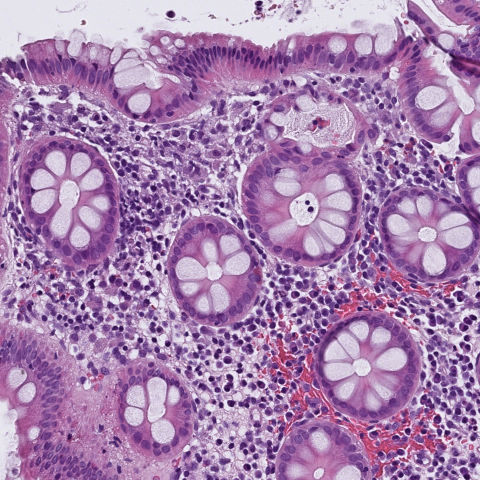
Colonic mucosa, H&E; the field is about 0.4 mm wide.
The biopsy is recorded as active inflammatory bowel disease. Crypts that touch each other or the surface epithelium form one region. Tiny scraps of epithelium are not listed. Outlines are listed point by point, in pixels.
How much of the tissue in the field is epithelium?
About 50%.
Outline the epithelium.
478,2 430,0 454,26 466,28 463,34 443,29 409,1 406,16 416,28 407,34 397,22 397,36 384,51 378,33 342,31 297,33 270,46 230,34 160,31 143,53 122,48 117,58 98,42 83,42 76,52 66,39 24,46 0,61 0,283 9,254 3,225 10,152 5,121 23,87 70,85 131,118 161,123 197,111 228,81 308,72 364,75 397,69 398,93 415,130 441,144 453,139 457,123 458,151 472,157 457,173 459,200 420,187 393,195 380,216 381,240 394,266 413,279 434,283 458,275 479,249; excluding 438,53 448,57 446,62 447,66 457,78 457,81 467,95 473,100 474,108 470,113 466,114 460,107 459,101 454,95 453,88 448,84 448,77 442,74 433,65 434,58
326,88 289,94 269,107 255,126 256,159 241,194 248,225 265,248 310,266 349,248 362,205 355,159 381,131 376,115; excluding 312,194 317,201 318,207 315,208 311,205 308,199 306,199 304,203 307,206 307,212 310,214 315,213 316,216 310,223 300,225 294,220 291,214 291,204 303,194; excluding 276,118 302,113 303,108 300,100 307,98 316,105 331,104 335,107 345,107 351,115 350,123 343,133 339,133 331,128 330,121 321,116 316,117 308,125 308,130 314,134 321,131 328,132 326,136 328,143 325,146 319,146 308,141 302,143 287,137 285,126 277,122
46,139 23,161 21,205 66,264 97,262 111,250 118,227 116,179 104,157 88,145 65,137; excluding 71,181 78,189 78,199 71,208 69,214 65,215 62,212 61,189 66,181
197,217 172,245 168,281 189,316 222,326 249,310 263,274 252,246 234,226 215,216
0,319 0,399 16,413 21,479 140,479 109,461 98,417 154,461 189,442 195,406 170,369 147,359 125,362 83,387 60,340; excluding 163,382 165,384 164,387 165,395 162,404 164,413 157,420 151,421 149,419 149,411 151,405 150,389 155,387 160,382
350,315 324,337 313,366 335,407 355,419 377,421 409,401 421,357 399,321 384,312
277,461 277,479 369,479 365,452 331,422 312,422 296,429